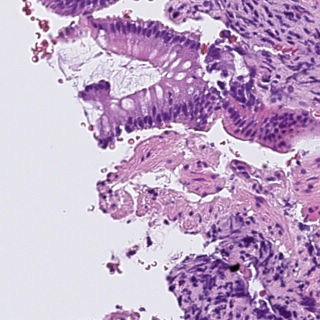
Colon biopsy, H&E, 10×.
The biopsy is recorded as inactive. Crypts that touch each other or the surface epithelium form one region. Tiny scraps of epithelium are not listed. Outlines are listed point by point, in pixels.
Epithelium makes up about 25% of the tissue, in 1 region, 1 cut by the border.
Epithelium:
37,0 61,17 77,16 78,37 89,35 104,50 148,63 160,75 149,87 120,97 111,93 113,87 106,80 80,93 84,102 100,111 95,127 103,147 114,143 123,131 129,134 175,123 202,132 217,119 234,137 279,153 309,136 319,136 319,118 306,111 267,107 236,86 212,86 204,79 202,48 195,35 150,19 93,15 120,0